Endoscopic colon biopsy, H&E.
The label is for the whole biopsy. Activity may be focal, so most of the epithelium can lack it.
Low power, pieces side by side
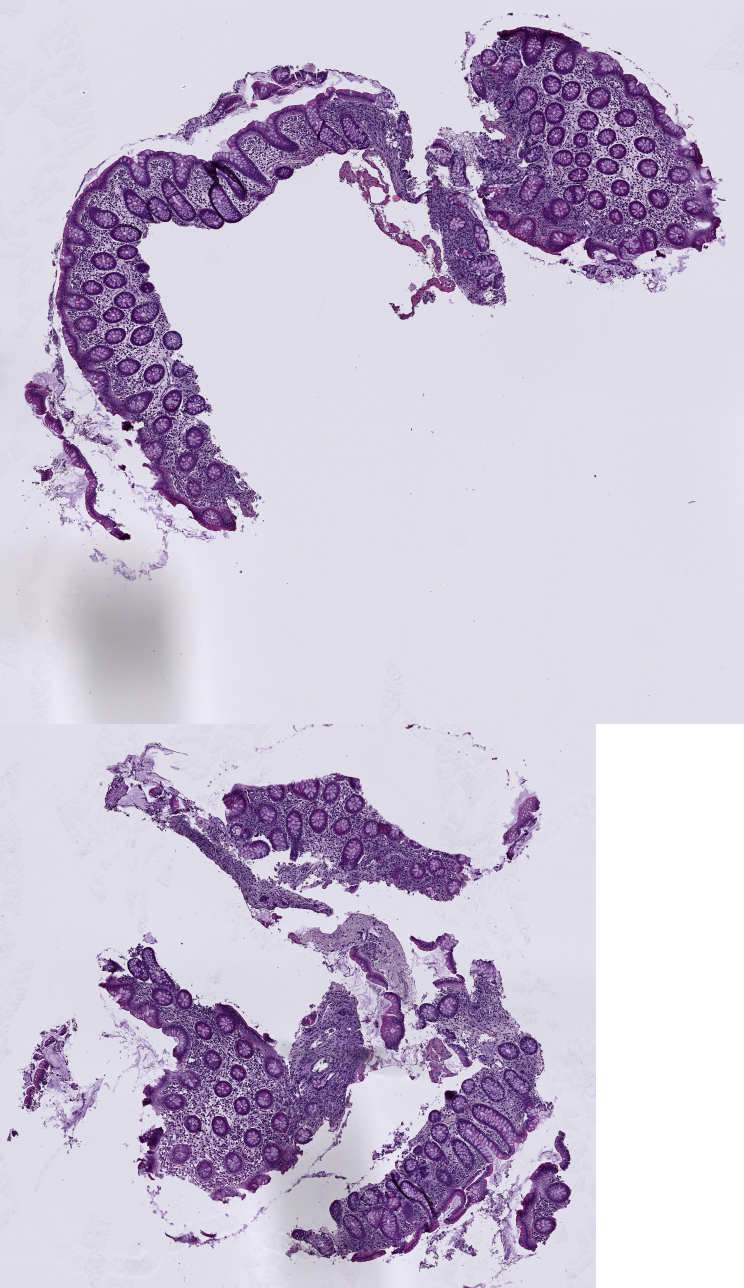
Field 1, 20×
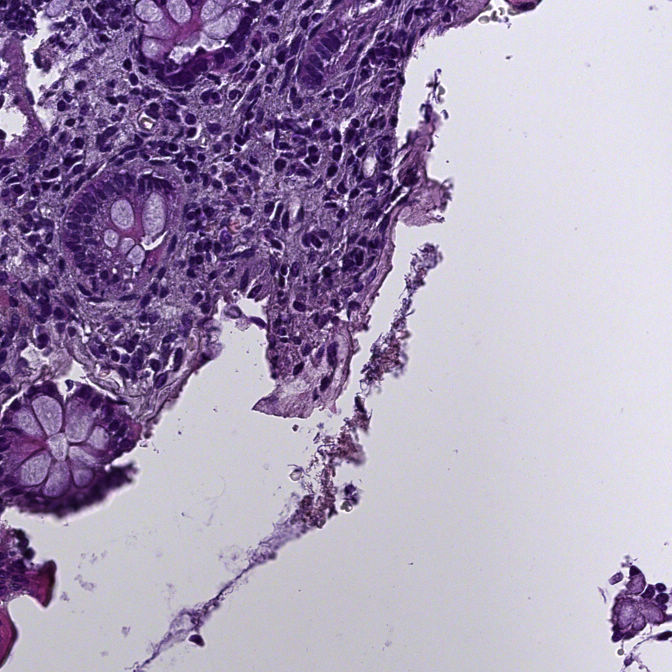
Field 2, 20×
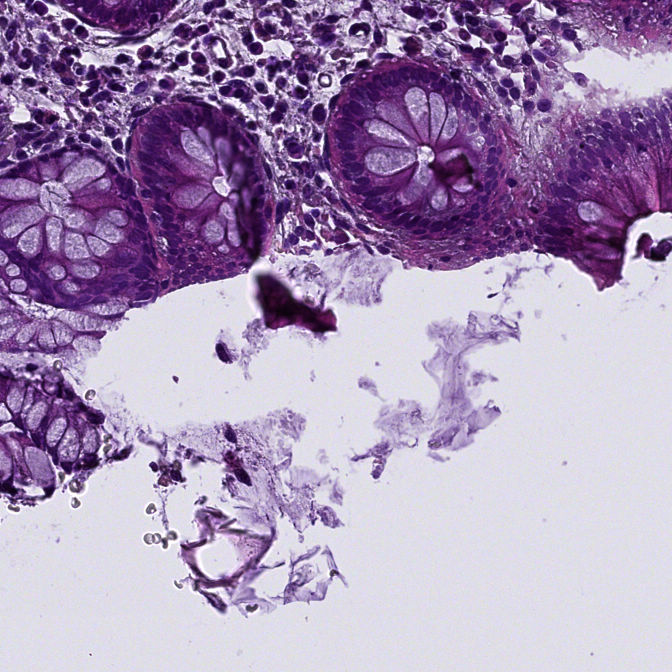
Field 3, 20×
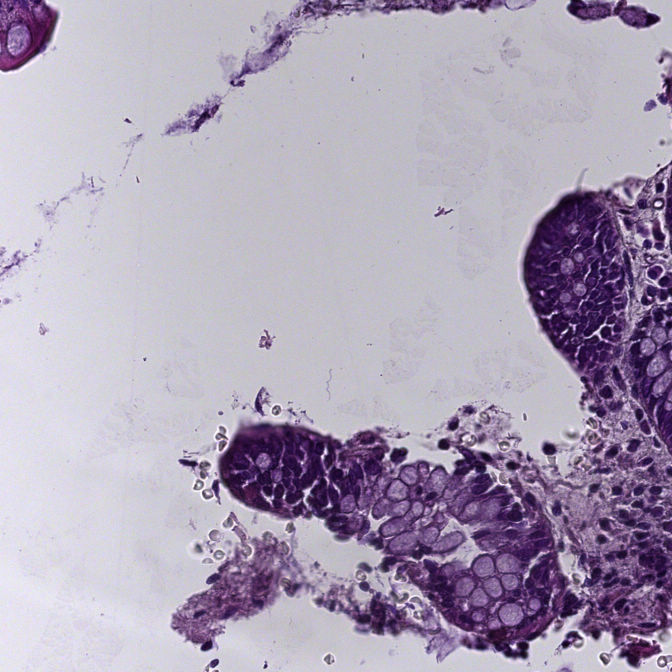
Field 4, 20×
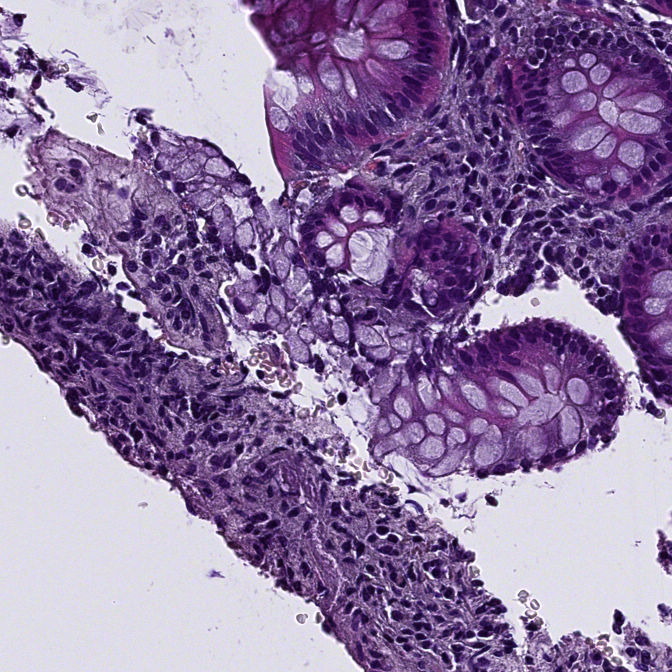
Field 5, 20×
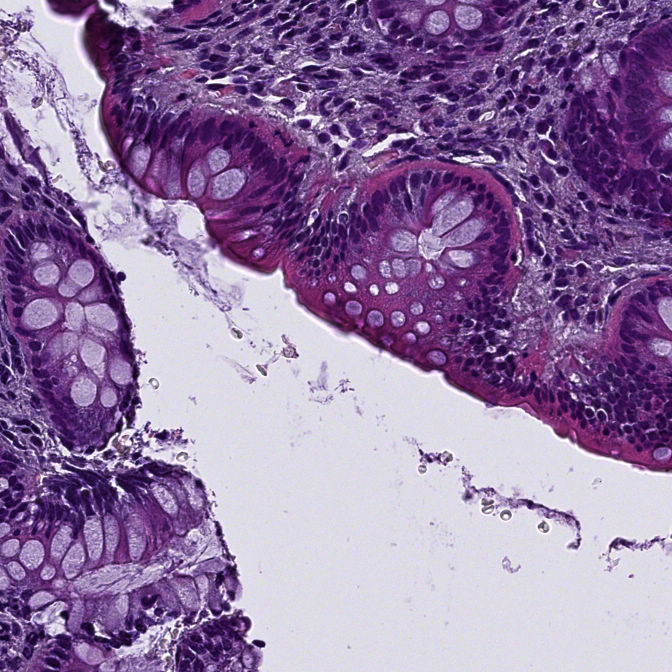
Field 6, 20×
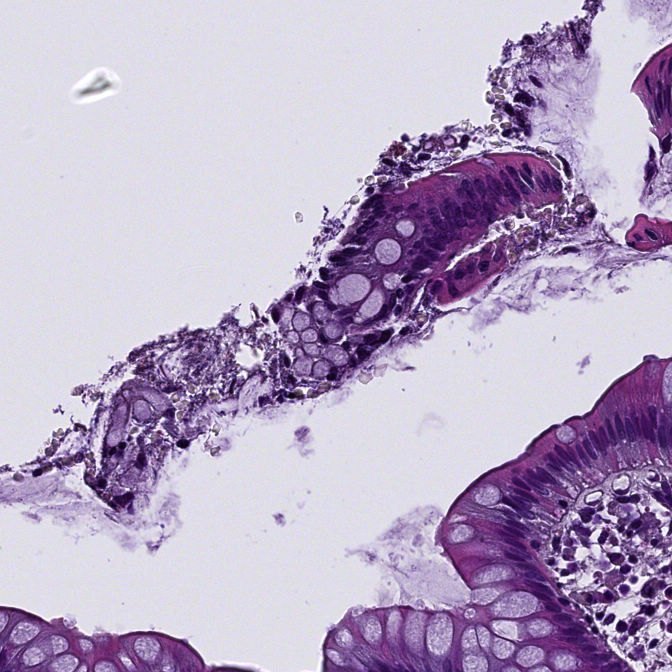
Inactive: the epithelium is free of neutrophils.